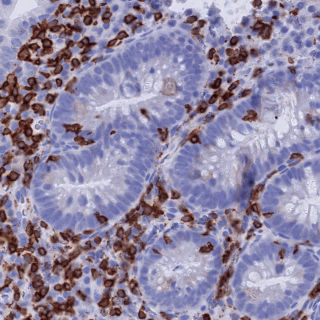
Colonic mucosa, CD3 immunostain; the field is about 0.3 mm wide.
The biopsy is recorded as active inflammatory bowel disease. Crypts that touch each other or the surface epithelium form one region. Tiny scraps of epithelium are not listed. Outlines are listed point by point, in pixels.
Epithelium:
62,0 34,0 37,7 15,19 10,16 18,0 0,0 0,83 19,66 26,44 54,18
191,34 165,30 134,41 61,93 50,125 77,148 41,160 29,181 37,214 52,230 105,229 141,198 208,73 207,53
319,63 270,72 186,137 168,170 178,196 205,211 241,207 260,180 319,151
210,235 198,230 180,230 164,236 146,251 140,283 153,304 165,309 190,309 214,287 224,258 220,245
311,254 276,240 254,246 234,273 237,308 258,319 274,319 295,307 311,289 318,272
319,159 293,167 260,197 266,223 285,239 319,245
Epithelium makes up about 50% of the tissue, in 6 regions, 4 cut by the border.